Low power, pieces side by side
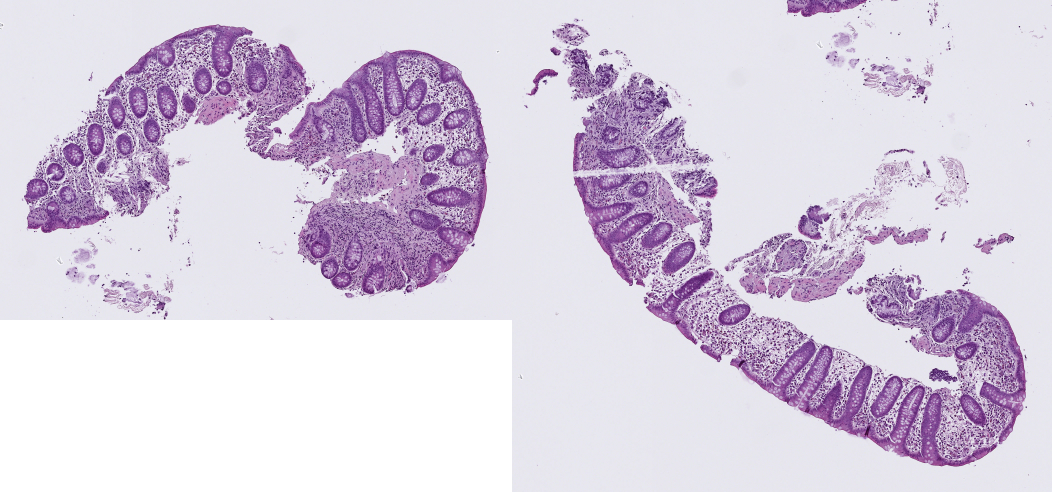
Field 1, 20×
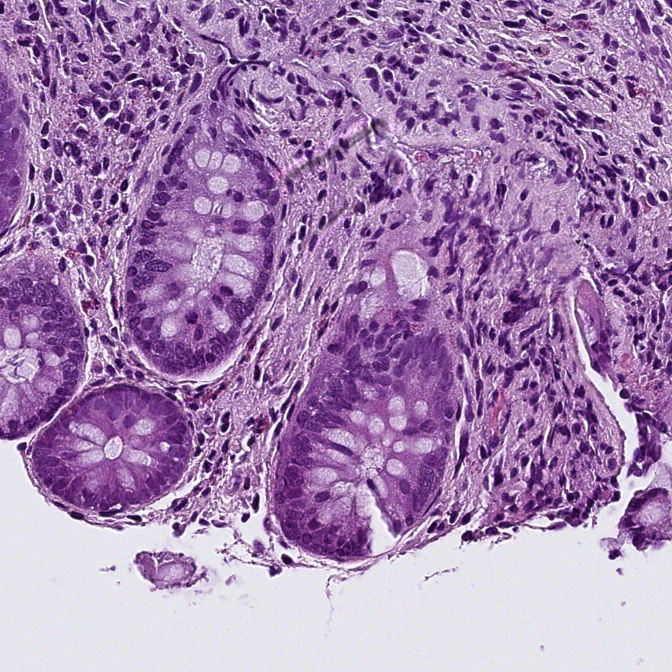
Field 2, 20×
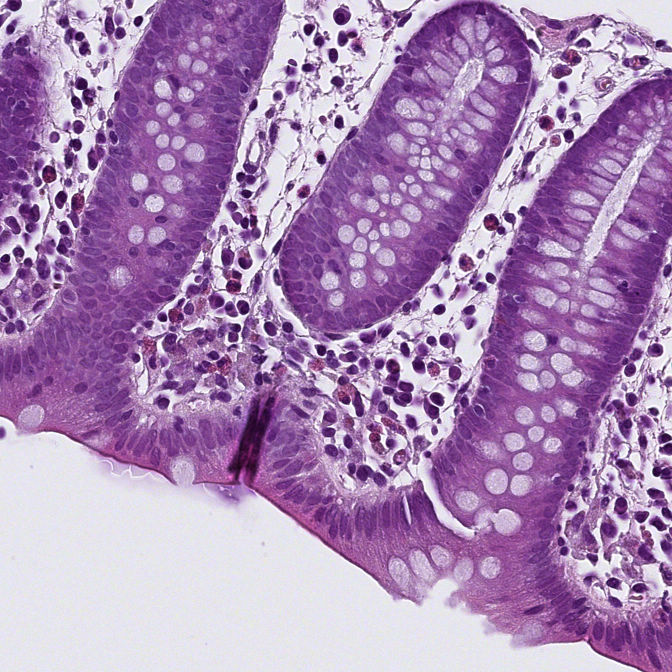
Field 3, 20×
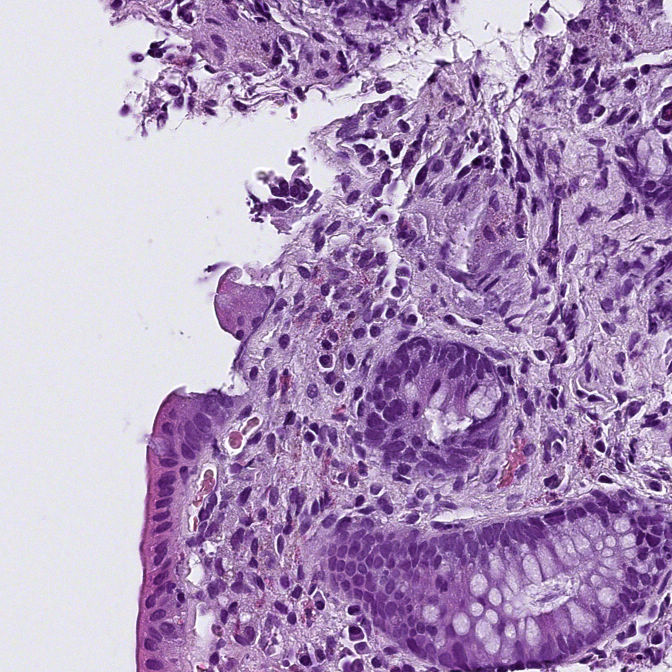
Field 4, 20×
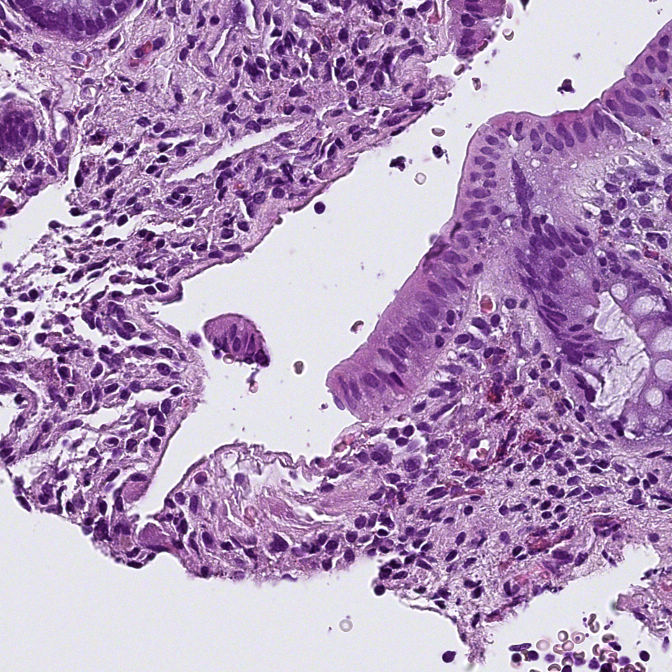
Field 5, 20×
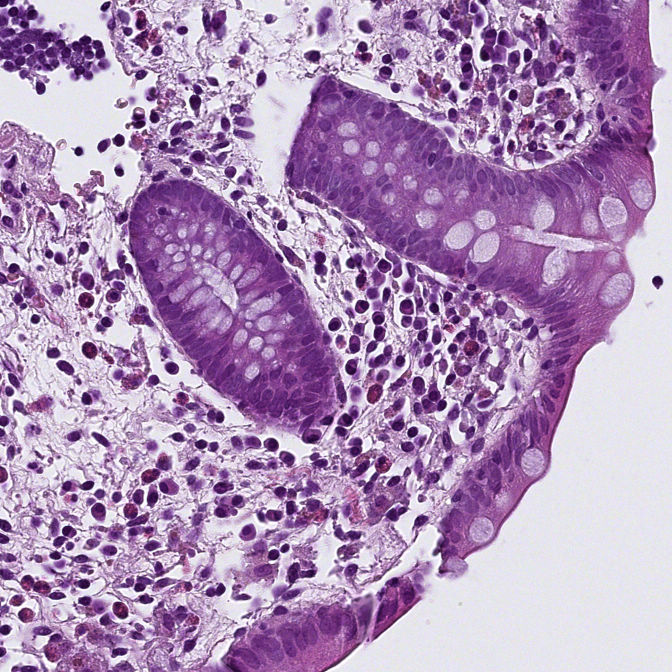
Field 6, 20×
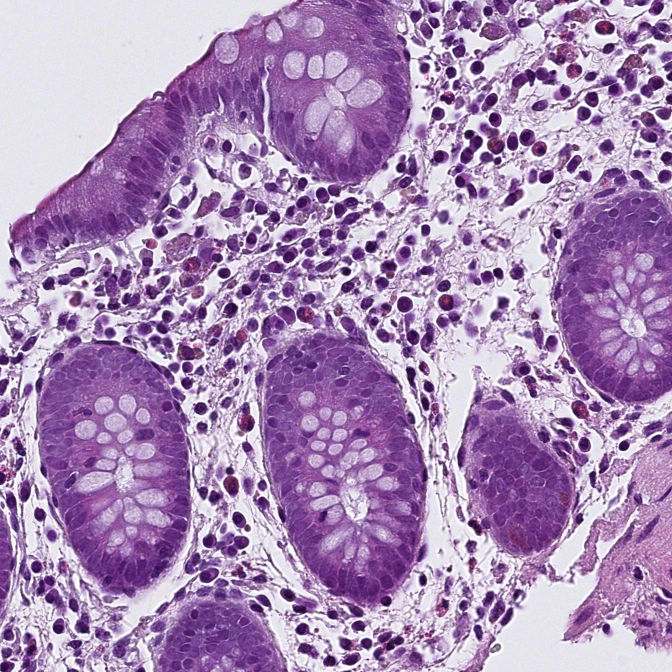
Endoscopic colon biopsy, H&E.
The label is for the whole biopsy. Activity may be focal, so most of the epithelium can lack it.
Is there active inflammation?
Inactive: the epithelium is free of neutrophils.